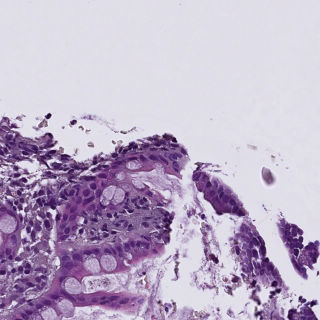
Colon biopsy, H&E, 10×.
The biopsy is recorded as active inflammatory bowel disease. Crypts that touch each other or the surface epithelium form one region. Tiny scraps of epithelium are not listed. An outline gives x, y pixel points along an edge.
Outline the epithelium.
1,203 0,267 10,263 14,259 21,245 21,237 24,226 24,222 20,214
184,147 177,143 173,150 126,152 95,175 58,194 62,211 54,247 60,267 43,295 0,319 67,319 77,309 130,316 150,311 153,305 145,294 133,291 128,282 113,288 110,278 144,265 169,243 172,224 163,196 146,184 137,186 132,176 161,166 166,174 178,177 189,159; excluding 161,213 157,224 134,237 101,245 70,243 78,235 84,219 89,216 112,217 125,208 130,194 138,194 147,199
193,173 191,179 195,189 217,213 238,218 246,216 241,202 221,180 202,170
243,223 232,240 230,250 240,264 242,277 252,284 279,283 281,276 268,258 265,241 251,223
283,220 279,229 281,240 289,253 293,268 302,278 307,279 308,272 313,270 318,262 319,242 311,241 306,244 302,229 295,223
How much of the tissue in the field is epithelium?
About 40%.